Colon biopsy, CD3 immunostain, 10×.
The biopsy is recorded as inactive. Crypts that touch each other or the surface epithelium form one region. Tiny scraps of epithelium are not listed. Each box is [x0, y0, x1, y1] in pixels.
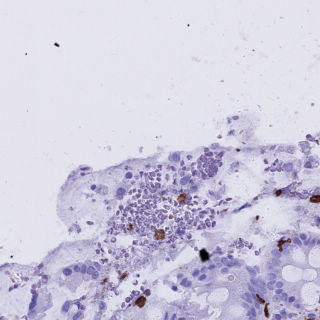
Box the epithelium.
[159, 230, 319, 319]
[55, 261, 109, 293]
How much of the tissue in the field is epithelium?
About 25%.